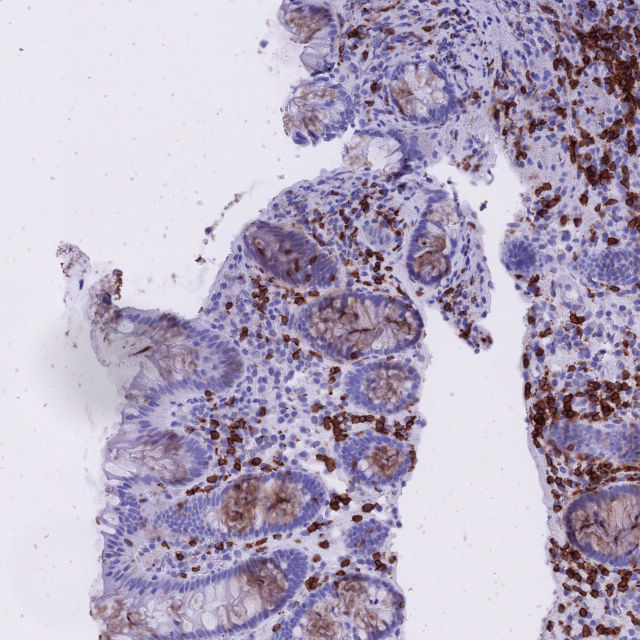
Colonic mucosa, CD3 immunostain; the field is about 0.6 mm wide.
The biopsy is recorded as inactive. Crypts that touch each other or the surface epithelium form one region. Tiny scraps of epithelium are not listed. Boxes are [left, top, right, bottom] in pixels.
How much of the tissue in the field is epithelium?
About 40%.
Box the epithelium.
[280, 0, 355, 147]
[389, 59, 457, 126]
[241, 221, 340, 288]
[340, 128, 428, 179]
[405, 189, 459, 286]
[500, 241, 639, 291]
[89, 291, 327, 639]
[288, 290, 424, 362]
[344, 360, 422, 417]
[339, 432, 411, 488]
[539, 422, 639, 463]
[563, 484, 639, 568]
[269, 573, 405, 639]
[342, 519, 390, 559]